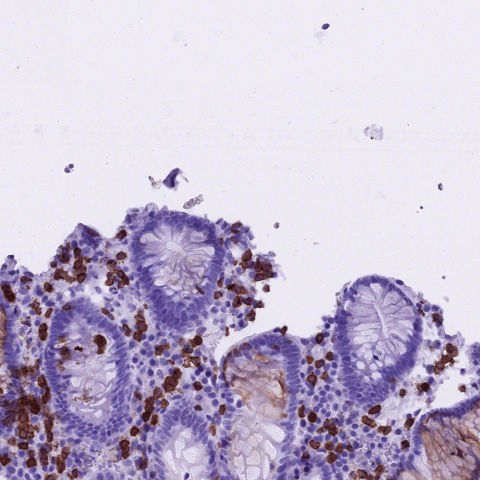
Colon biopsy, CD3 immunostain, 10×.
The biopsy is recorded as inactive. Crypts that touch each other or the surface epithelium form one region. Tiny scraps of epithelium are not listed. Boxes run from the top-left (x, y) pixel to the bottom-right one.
Epithelium makes up about 50% of the tissue, in 6 regions, 3 cut by the border.
Epithelium:
(131, 211) to (225, 332)
(0, 288) to (25, 437)
(44, 298) to (133, 446)
(149, 332) to (332, 479)
(333, 275) to (423, 407)
(388, 394) to (479, 479)